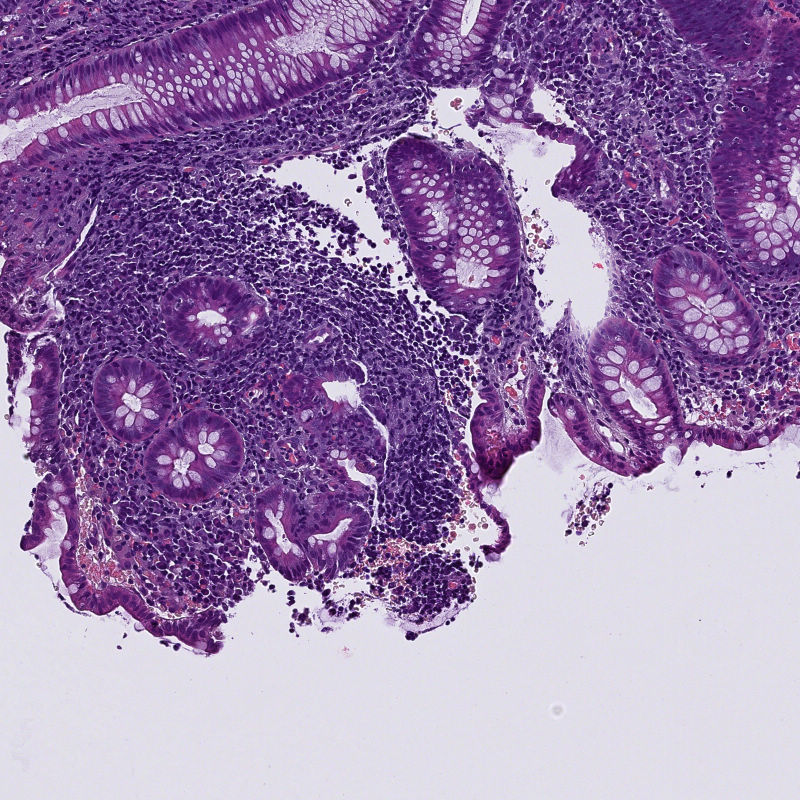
Colon biopsy, H&E, 10×.
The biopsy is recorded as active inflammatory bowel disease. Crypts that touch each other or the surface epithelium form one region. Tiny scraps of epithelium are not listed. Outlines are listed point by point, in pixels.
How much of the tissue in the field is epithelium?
About 40%.
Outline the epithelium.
415,0 269,0 23,86 0,99 0,126 115,84 131,85 139,97 41,132 0,163 0,187 87,147 253,117 360,74
434,0 410,50 411,72 435,87 474,87 479,96 463,111 467,125 473,130 480,125 490,127 494,122 520,125 544,138 572,146 574,157 554,179 551,194 554,197 575,197 584,191 599,173 598,148 580,132 564,124 549,122 536,112 532,98 534,90 523,69 512,60 503,58 498,50 500,34 514,0 481,0 475,21 465,35 462,34 466,5 472,0
656,0 677,32 717,65 763,50 769,56 769,80 737,90 724,107 710,173 739,259 767,280 799,277 799,27 762,24 756,0
0,242 0,256 5,260 0,275 0,320 9,328 4,335 8,347 7,381 18,382 23,375 24,358 32,360 28,386 29,432 25,440 29,456 45,473 35,493 32,518 20,543 22,548 30,550 42,544 54,526 62,523 64,537 59,544 58,563 66,591 76,608 97,615 123,612 156,637 175,638 195,649 218,652 225,636 221,626 227,622 221,610 208,610 182,619 164,618 124,587 98,587 91,583 80,565 77,488 59,433 59,357 54,346 40,334 30,336 45,323 46,316 42,313 23,315 16,310 16,299 34,282 41,265 30,250 17,252
404,138 389,149 387,178 416,276 438,306 479,321 513,287 521,263 501,172 478,156
661,257 654,275 656,305 692,358 710,368 747,363 761,347 764,330 738,291 694,252 671,250
122,359 107,365 98,375 94,403 111,434 126,442 138,442 166,420 173,398 168,382 144,361
175,286 165,296 162,313 170,337 186,354 237,360 257,345 255,330 268,317 262,300 249,289 205,276
352,364 315,364 293,375 283,388 310,435 318,463 339,485 310,502 282,487 257,499 256,538 272,567 289,581 311,572 330,580 338,578 359,554 371,525 362,507 370,492 349,477 346,463 351,461 356,470 380,484 388,443 362,406 333,400 324,386 333,382 362,385 364,373
799,408 781,417 776,424 751,432 691,423 684,417 657,350 629,322 608,320 594,333 587,357 591,380 604,407 631,441 627,450 617,452 603,442 585,408 575,398 563,393 548,395 549,381 542,373 536,373 524,404 524,425 508,432 500,396 482,375 471,385 480,399 470,424 473,452 470,454 467,444 460,441 455,448 475,502 501,532 494,545 482,546 482,552 490,559 504,552 511,542 508,522 486,501 485,492 497,491 515,460 539,442 545,407 561,422 587,459 610,472 632,477 650,473 661,465 664,452 672,446 681,455 694,444 715,445 734,452 770,446 789,428 799,427
224,418 194,411 160,436 146,456 150,483 179,502 198,503 230,481 240,469 244,450